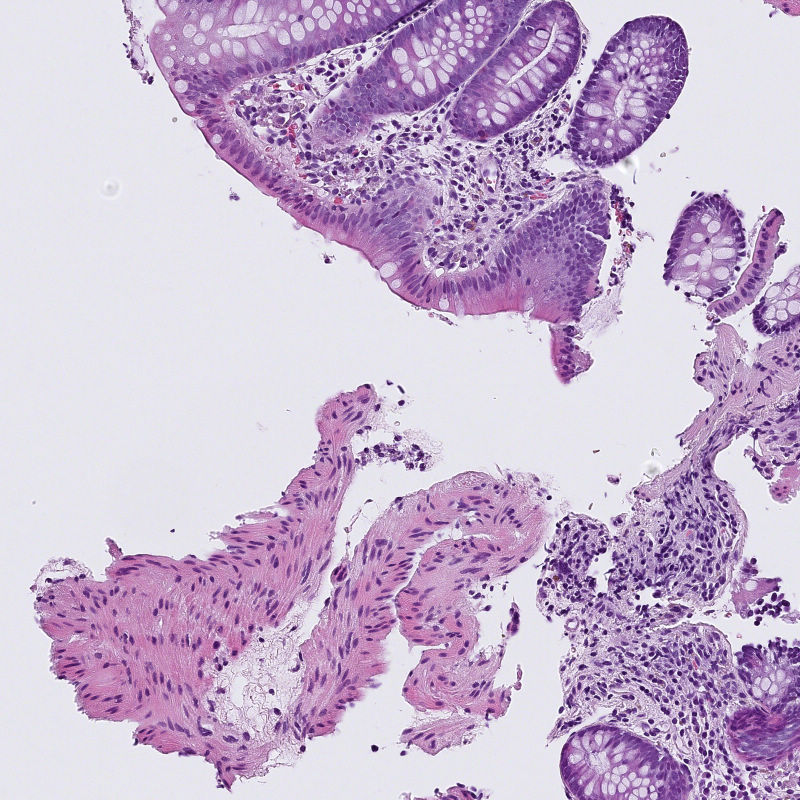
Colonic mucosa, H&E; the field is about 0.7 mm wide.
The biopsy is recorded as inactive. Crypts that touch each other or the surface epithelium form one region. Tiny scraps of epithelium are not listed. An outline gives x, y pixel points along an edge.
Epithelium makes up about 30% of the tissue, in 8 regions, 6 cut by the border.
Epithelium:
155,0 164,18 149,38 153,57 183,112 221,159 275,198 299,225 358,251 379,272 390,266 382,279 405,301 457,316 527,313 549,324 551,359 561,382 568,384 588,367 589,357 575,341 610,234 601,182 576,186 496,246 480,267 436,274 423,261 431,211 425,185 397,177 376,204 336,207 283,162 268,158 229,114 228,96 240,85 364,42 436,0
579,18 563,0 546,3 492,58 531,0 447,0 397,34 314,116 315,136 331,145 355,140 381,118 428,109 469,77 449,119 453,131 472,142 499,136 531,117 571,77 582,46
668,17 628,22 595,64 567,134 583,163 603,169 621,162 669,116 688,76 690,52 683,29
698,199 683,212 670,239 665,279 691,283 696,294 708,303 707,310 714,321 755,304 752,320 762,335 781,338 796,330 799,268 777,284 791,292 788,296 769,299 761,293 778,254 781,213 776,211 762,225 751,261 742,271 740,263 747,254 748,243 734,206 718,194
799,454 780,471 779,478 772,485 770,493 777,501 788,499 799,490
798,639 789,644 777,636 737,654 735,676 755,702 729,723 730,746 744,762 768,766 799,751
754,557 745,559 739,568 738,577 731,576 728,580 731,588 730,600 735,611 742,616 745,616 752,606 761,605 765,596 780,590 778,578 758,575 760,571 757,559
561,750 561,777 576,799 689,796 690,774 685,765 614,724 587,726 573,733